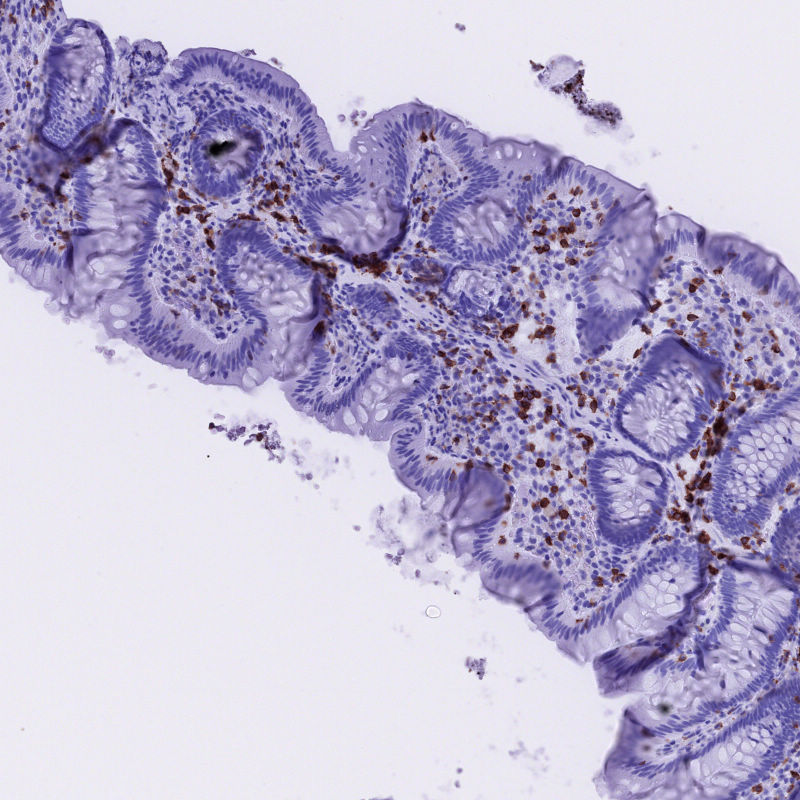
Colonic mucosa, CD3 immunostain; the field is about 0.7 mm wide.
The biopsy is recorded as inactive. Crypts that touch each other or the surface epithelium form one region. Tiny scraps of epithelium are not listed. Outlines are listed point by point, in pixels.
Epithelium:
0,63 0,133 3,130 6,119 8,117 12,100 12,87
59,28 43,58 32,139 70,171 72,222 59,246 37,239 22,200 0,180 0,256 65,317 94,318 111,340 203,385 249,394 274,380 295,412 329,432 387,442 396,480 435,512 450,553 478,573 482,589 517,607 565,657 590,663 605,696 630,697 599,777 611,799 739,799 766,781 799,733 799,673 700,747 666,760 654,749 750,702 774,680 799,624 799,502 780,518 767,563 722,559 717,614 690,655 680,650 712,569 702,548 659,548 610,601 577,616 558,575 509,548 513,498 495,470 428,449 420,408 441,369 426,341 393,335 335,392 321,275 246,219 221,235 215,266 248,328 215,341 159,298 150,262 169,200 157,140 129,117 103,126 117,74 103,27 73,17
161,77 161,86 170,92 201,80 221,81 281,114 307,163 340,183 339,188 311,190 304,197 304,221 327,253 351,263 390,253 403,242 410,228 406,195 415,154 421,145 435,143 459,168 463,188 437,209 428,238 452,261 440,291 467,318 492,321 505,311 507,285 481,267 505,261 520,249 539,203 572,196 600,213 585,248 585,305 578,321 580,343 593,357 610,351 645,316 662,264 682,255 697,258 717,276 761,297 799,333 799,281 779,255 736,234 712,232 676,212 661,213 643,191 535,139 490,137 455,115 411,102 376,115 340,150 299,83 264,62 226,49 188,49
236,111 223,111 206,121 189,148 193,189 204,198 224,201 238,195 263,154 260,131
349,292 348,301 370,323 389,325 401,317 398,299 391,290 378,282 362,283
679,337 668,337 650,351 640,374 620,394 614,410 617,431 650,456 667,463 688,453 726,396 721,357
606,448 585,463 595,499 596,524 604,539 628,551 646,541 659,525 667,506 669,478 661,466 630,450
799,385 741,422 719,453 706,510 726,538 759,531 799,475
Epithelium makes up about 60% of the tissue, in 8 regions, 4 cut by the border.